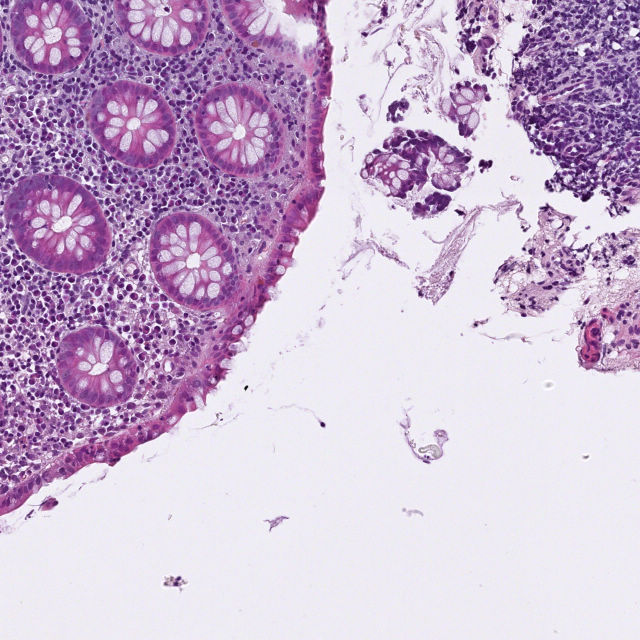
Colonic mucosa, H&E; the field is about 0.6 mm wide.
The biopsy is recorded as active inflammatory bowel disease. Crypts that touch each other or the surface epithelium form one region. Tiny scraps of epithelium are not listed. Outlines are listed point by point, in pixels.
Epithelium makes up about 35% of the tissue, in 9 regions, 3 cut by the border.
Epithelium:
(328, 0) (281, 0) (284, 13) (299, 21) (310, 21) (318, 29) (317, 42) (301, 49) (295, 38) (281, 31) (279, 24) (272, 32) (268, 30) (273, 14) (266, 10) (264, 0) (221, 0) (228, 22) (243, 39) (284, 59) (303, 61) (315, 77) (308, 122) (307, 174) (290, 203) (268, 257) (250, 277) (221, 231) (199, 214) (176, 213) (154, 230) (149, 260) (163, 289) (183, 306) (202, 312) (219, 312) (224, 317) (208, 331) (207, 348) (199, 369) (186, 378) (171, 406) (157, 418) (110, 441) (76, 448) (25, 482) (1, 493) (0, 516) (18, 509) (55, 479) (65, 480) (93, 463) (115, 464) (139, 445) (169, 432) (187, 412) (199, 409) (207, 395) (225, 378) (239, 351) (241, 338) (272, 298) (278, 281) (293, 265) (299, 234) (315, 217) (325, 191) (321, 184) (326, 179) (322, 145) (333, 83) (332, 53) (323, 27)
(12, 11) (11, 39) (16, 53) (30, 68) (54, 75) (70, 70) (85, 59) (92, 46) (92, 26) (74, 2) (19, 0)
(100, 90) (92, 99) (87, 116) (101, 146) (133, 167) (158, 165) (169, 154) (177, 134) (173, 115) (162, 97) (145, 85) (119, 81)
(115, 0) (120, 29) (148, 51) (186, 54) (205, 36) (210, 19) (205, 0)
(218, 86) (202, 100) (195, 117) (207, 157) (224, 171) (245, 178) (273, 170) (288, 142) (276, 111) (247, 85)
(365, 155) (364, 166) (359, 171) (361, 178) (377, 190) (372, 180) (380, 181) (398, 199) (429, 180) (435, 190) (422, 202) (413, 204) (413, 219) (431, 217) (447, 208) (452, 199) (449, 193) (460, 187) (470, 161) (466, 154) (437, 135) (424, 130) (404, 132) (398, 127) (393, 136) (383, 141) (381, 149) (376, 147)
(468, 81) (458, 84) (450, 94) (447, 112) (450, 120) (457, 125) (459, 132) (467, 138) (474, 134) (480, 122) (479, 109) (475, 105) (489, 99) (484, 86)
(22, 181) (7, 200) (5, 217) (26, 254) (62, 273) (85, 272) (105, 259) (109, 228) (83, 186) (57, 174)
(67, 336) (61, 344) (57, 368) (71, 395) (95, 407) (110, 407) (131, 396) (139, 372) (120, 336) (100, 327)